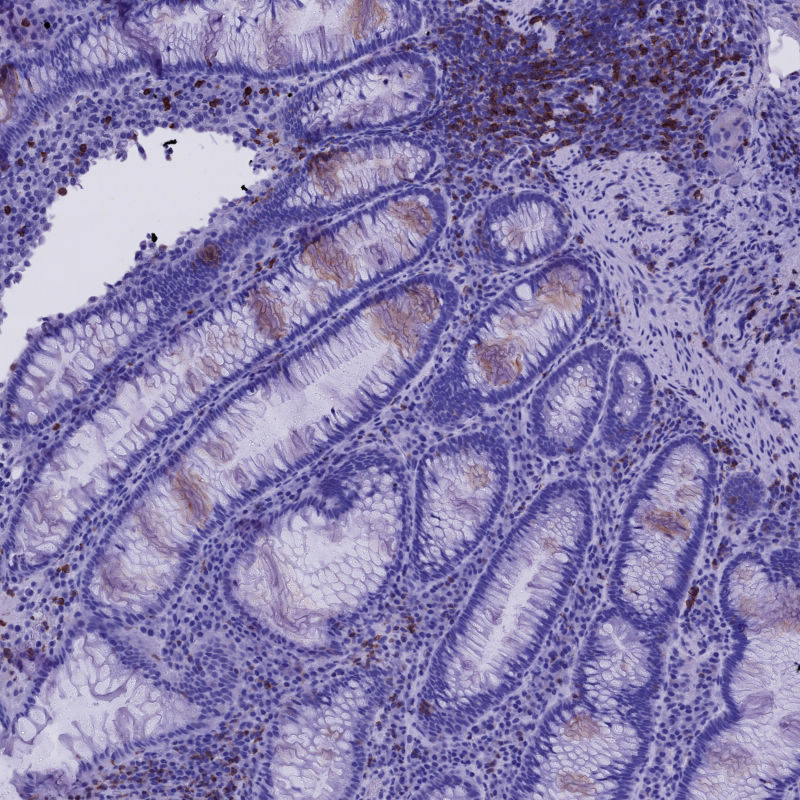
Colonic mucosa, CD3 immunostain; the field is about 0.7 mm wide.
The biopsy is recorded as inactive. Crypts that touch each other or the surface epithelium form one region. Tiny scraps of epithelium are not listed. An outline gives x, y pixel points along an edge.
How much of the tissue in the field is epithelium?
About 55%.
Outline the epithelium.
0,175 78,93 145,71 264,81 328,71 417,34 424,13 410,0 154,0 101,13 31,55 0,59
436,71 429,60 402,50 364,61 296,95 277,111 277,127 290,140 318,146 328,136 411,122 429,112
427,139 391,133 310,156 183,260 30,339 10,367 3,432 18,439 72,416 26,477 0,539 0,595 7,565 28,576 60,557 146,457 222,389 362,291 428,256 447,224 447,205 439,193 414,187 322,231 302,231 273,271 175,328 139,364 115,372 248,248 425,178 437,160
553,198 521,192 492,202 475,231 480,257 498,267 520,268 559,249 569,237 569,221
450,280 423,274 363,300 212,408 130,494 81,574 81,614 56,649 35,657 16,705 0,692 4,757 28,753 56,705 83,690 108,706 58,737 66,759 58,767 15,777 21,799 58,799 105,767 208,728 232,704 241,669 226,637 204,637 171,670 135,629 181,593 224,523 368,423 422,372 459,304; excluding 322,385 328,404 326,410 304,424 293,426 284,437 268,442 259,449 252,449 244,457 239,456 239,452 245,446 245,441 257,432 268,410 280,408 298,398 304,398 309,389 318,384
595,271 577,258 562,258 495,299 432,386 424,407 427,419 436,426 455,426 482,406 497,406 525,391 591,317 601,294
638,351 622,353 611,368 611,352 596,344 561,366 531,402 534,448 546,457 579,453 597,422 608,379 610,397 600,426 603,442 617,450 640,437 652,410 654,377
509,447 483,432 439,443 418,463 414,499 398,458 355,454 234,543 220,574 225,600 280,645 338,655 347,629 391,587 411,534 402,595 444,578 483,541 509,488
586,482 549,484 489,561 416,696 417,718 431,740 464,733 517,689 535,662 592,538
699,439 667,444 629,497 608,606 578,654 574,694 544,716 508,799 632,799 718,462
742,472 727,482 723,491 723,503 733,519 745,522 760,509 766,488 758,478
794,549 745,551 723,572 720,606 733,639 720,680 724,711 698,736 673,799 784,799 799,782
387,664 368,660 283,705 265,737 256,799 355,798 367,738 393,689
477,787 467,778 457,774 447,774 432,781 411,799 482,799